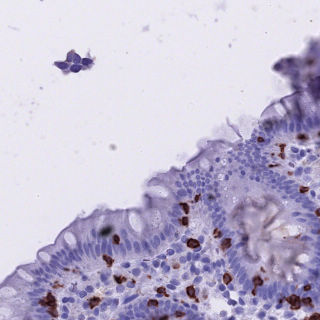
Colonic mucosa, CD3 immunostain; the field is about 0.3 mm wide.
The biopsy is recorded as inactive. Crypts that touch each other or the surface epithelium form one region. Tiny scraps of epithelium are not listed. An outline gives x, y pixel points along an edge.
Epithelium makes up about 65% of the tissue, in 2 regions, 2 cut by the border.
Epithelium:
319,74 270,104 247,137 211,141 183,166 156,174 139,205 72,222 0,284 0,319 59,319 62,284 154,255 193,218 214,237 243,294 319,308 319,205 287,161 292,144 319,139
115,319 209,319 194,308 151,297 123,308